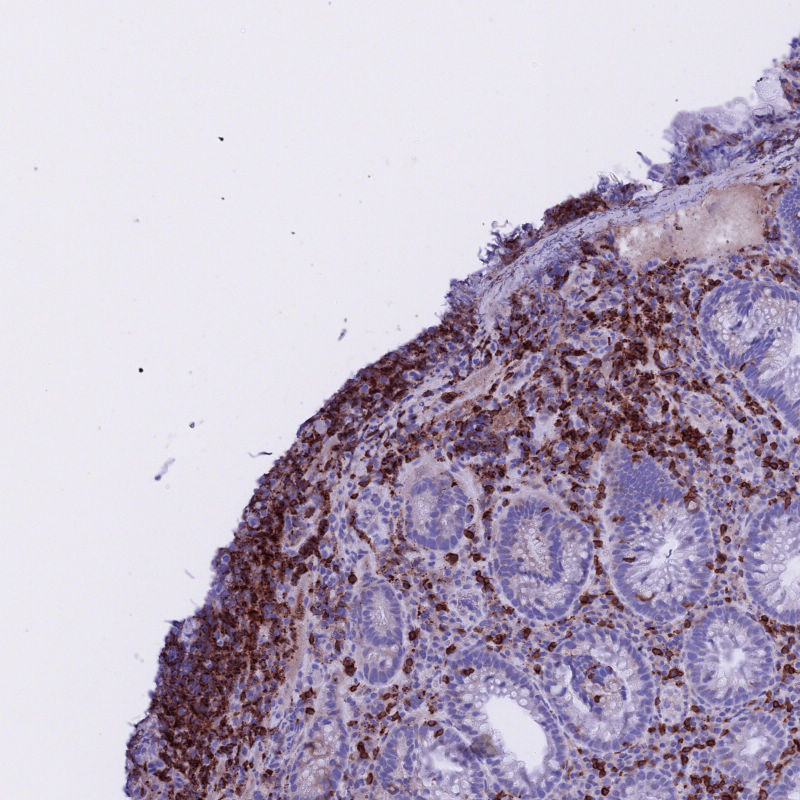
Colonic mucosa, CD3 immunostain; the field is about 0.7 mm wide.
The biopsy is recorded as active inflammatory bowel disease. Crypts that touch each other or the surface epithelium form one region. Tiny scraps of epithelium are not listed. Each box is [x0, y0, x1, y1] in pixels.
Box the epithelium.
[776, 181, 799, 257]
[700, 282, 799, 434]
[405, 468, 473, 551]
[494, 494, 593, 621]
[607, 445, 713, 621]
[741, 497, 799, 623]
[351, 581, 404, 685]
[543, 628, 655, 752]
[685, 606, 773, 706]
[288, 680, 349, 799]
[369, 648, 567, 799]
[715, 711, 788, 782]
[768, 757, 799, 799]
[606, 770, 679, 799]
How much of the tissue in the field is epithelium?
About 30%.